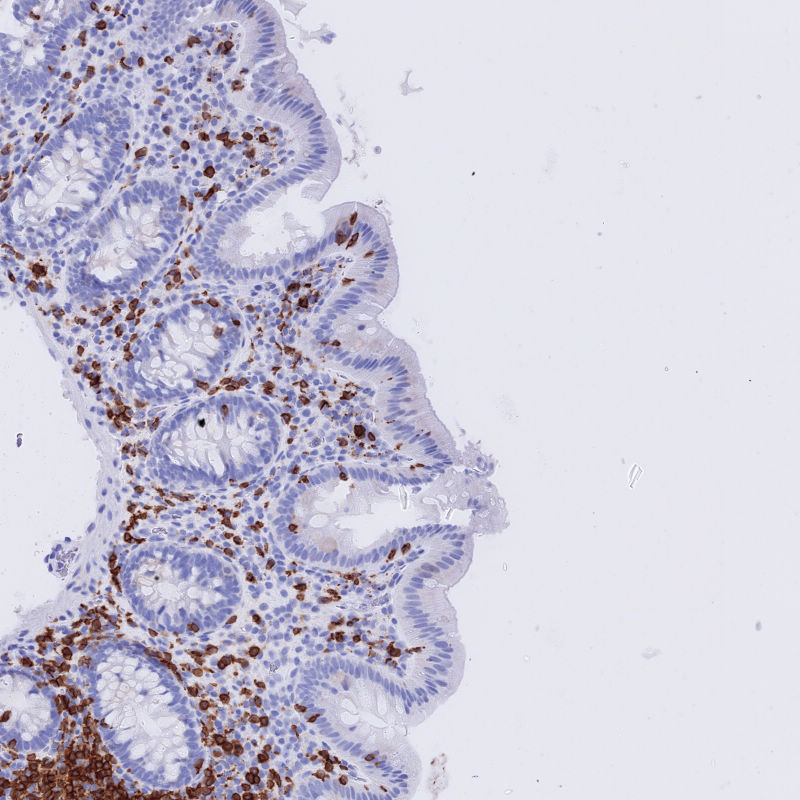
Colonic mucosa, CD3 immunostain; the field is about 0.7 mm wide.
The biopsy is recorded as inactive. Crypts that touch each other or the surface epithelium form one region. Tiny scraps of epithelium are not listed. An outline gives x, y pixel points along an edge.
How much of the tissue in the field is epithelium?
About 50%.
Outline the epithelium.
(113, 97) (60, 126) (0, 207) (5, 238) (30, 257) (56, 249) (95, 217) (65, 271) (68, 295) (86, 307) (139, 287) (176, 247) (189, 212) (179, 185) (151, 178) (95, 214) (131, 151) (130, 105); excluding (63, 178) (69, 183) (69, 185) (64, 190) (60, 199) (55, 203) (54, 214) (50, 215) (47, 213) (50, 209) (50, 206) (41, 204) (40, 201) (57, 185) (57, 182) (61, 178)
(110, 0) (15, 1) (12, 15) (28, 31) (21, 37) (0, 31) (0, 92) (16, 105) (48, 92) (72, 37)
(151, 0) (143, 13) (142, 35) (157, 46) (175, 44) (210, 22) (238, 24) (245, 34) (245, 70) (251, 77) (245, 98) (253, 113) (286, 126) (298, 144) (287, 167) (216, 213) (192, 257) (197, 276) (249, 285) (283, 279) (336, 251) (355, 259) (309, 332) (309, 350) (322, 364) (377, 387) (383, 430) (407, 465) (321, 467) (287, 489) (270, 514) (271, 525) (288, 556) (336, 571) (357, 572) (415, 549) (429, 550) (398, 597) (400, 619) (416, 656) (410, 677) (397, 679) (361, 660) (326, 655) (301, 669) (295, 687) (296, 712) (376, 782) (356, 784) (316, 775) (299, 785) (293, 799) (410, 799) (421, 761) (406, 740) (408, 727) (429, 716) (431, 704) (443, 703) (463, 677) (463, 644) (447, 593) (473, 561) (474, 535) (495, 534) (508, 524) (506, 503) (488, 479) (495, 459) (481, 451) (479, 442) (462, 451) (456, 448) (426, 395) (416, 351) (378, 318) (399, 286) (398, 256) (384, 214) (360, 201) (347, 201) (325, 213) (320, 236) (305, 232) (285, 250) (266, 252) (259, 259) (240, 252) (253, 233) (245, 223) (251, 211) (272, 207) (289, 187) (306, 179) (316, 182) (304, 186) (301, 195) (321, 201) (343, 160) (336, 132) (315, 89) (298, 70) (276, 9) (266, 0); excluding (362, 690) (364, 690) (366, 692) (365, 693) (370, 696) (371, 705) (368, 710) (382, 720) (384, 720) (388, 714) (394, 715) (395, 733) (391, 739) (388, 739) (384, 736) (384, 730) (382, 728) (371, 726) (366, 732) (364, 732) (362, 729) (365, 725) (365, 722) (361, 719) (353, 725) (345, 724) (341, 720) (340, 715) (342, 712) (347, 711) (353, 715) (358, 715) (361, 710) (364, 710) (360, 699) (360, 693); excluding (440, 510) (445, 510) (447, 508) (457, 508) (460, 510) (470, 509) (472, 511) (470, 522) (467, 526) (441, 524); excluding (410, 486) (411, 499) (422, 511) (420, 518) (426, 521) (422, 525) (396, 528) (370, 545) (358, 548) (353, 544) (352, 530) (335, 523) (341, 515) (352, 515) (363, 503) (370, 506) (374, 501) (393, 497) (389, 488) (394, 485); excluding (353, 481) (349, 487) (350, 493) (346, 496) (346, 499) (336, 507) (335, 511) (331, 513) (326, 513) (318, 511) (316, 509) (315, 502) (320, 501) (322, 499) (320, 495) (321, 490) (325, 490) (330, 493) (334, 490) (340, 481) (347, 481) (350, 478)
(240, 317) (212, 299) (195, 299) (163, 315) (127, 358) (125, 384) (145, 404) (165, 404) (199, 392) (216, 380) (243, 344)
(277, 416) (250, 394) (201, 401) (177, 413) (156, 434) (151, 474) (171, 485) (242, 481) (264, 469) (279, 450); excluding (190, 422) (192, 422) (197, 429) (203, 431) (208, 428) (214, 418) (217, 425) (222, 429) (222, 437) (216, 446) (217, 454) (223, 466) (221, 473) (216, 471) (207, 456) (201, 458) (198, 454) (191, 455) (189, 453) (188, 443) (190, 438) (187, 434) (187, 427)
(93, 643) (81, 660) (81, 675) (108, 749) (144, 785) (166, 792) (189, 785) (204, 767) (206, 751) (171, 664) (135, 639) (111, 636); excluding (136, 711) (146, 705) (146, 710) (155, 721) (161, 717) (175, 717) (176, 721) (168, 727) (164, 727) (160, 736) (150, 736) (138, 723)
(118, 571) (132, 611) (173, 637) (216, 631) (235, 616) (244, 599) (234, 568) (212, 553) (171, 543) (146, 545)
(1, 668) (1, 744) (16, 753) (47, 750) (63, 722) (59, 695) (49, 682) (28, 669)